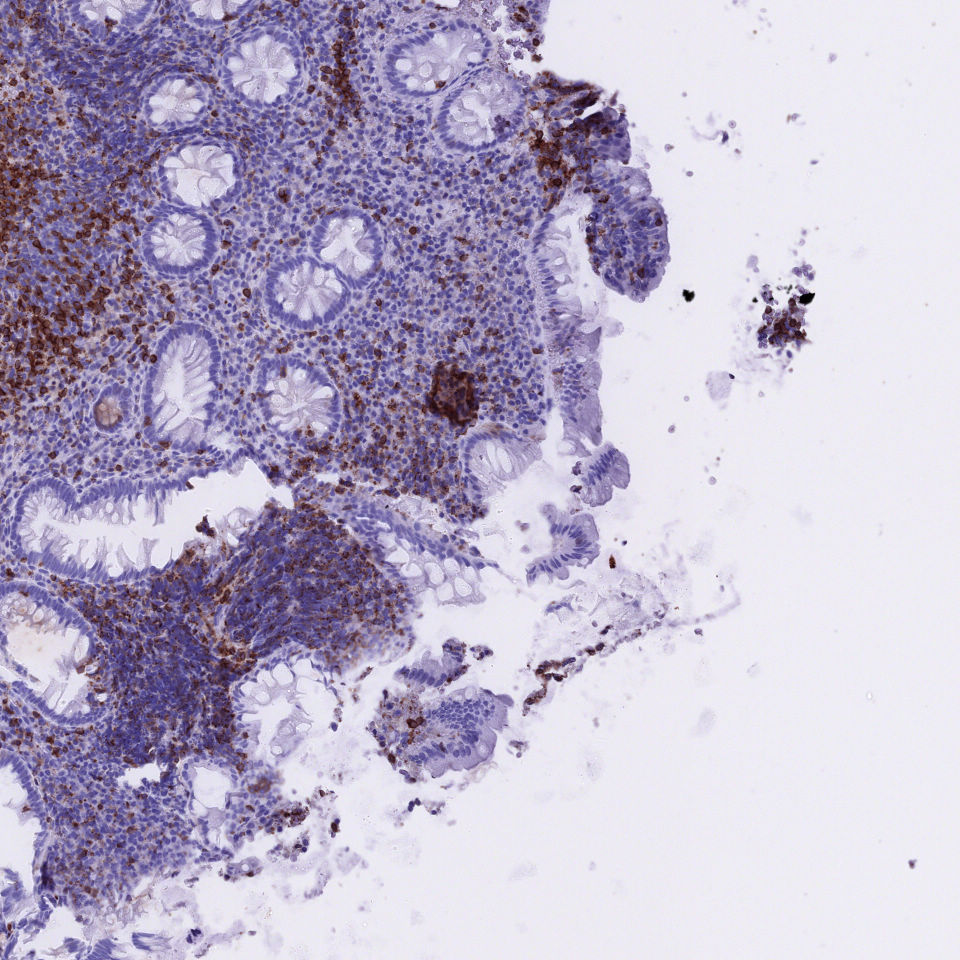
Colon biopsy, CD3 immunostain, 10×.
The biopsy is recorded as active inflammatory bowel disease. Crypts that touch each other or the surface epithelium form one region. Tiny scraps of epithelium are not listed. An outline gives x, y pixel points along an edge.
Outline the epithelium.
(65, 0) (71, 19) (91, 37) (107, 43) (116, 42) (141, 24) (155, 0)
(191, 75) (182, 72) (164, 74) (149, 85) (144, 96) (143, 115) (151, 126) (171, 132) (195, 125) (205, 115) (206, 92)
(181, 3) (191, 21) (201, 26) (211, 27) (225, 24) (238, 18) (251, 6) (254, 0) (181, 0)
(280, 30) (256, 29) (239, 38) (223, 56) (222, 82) (232, 95) (251, 107) (278, 107) (293, 97) (301, 83) (301, 52) (295, 40)
(394, 43) (382, 67) (392, 92) (423, 99) (448, 91) (434, 124) (448, 150) (477, 153) (519, 133) (527, 120) (529, 90) (513, 71) (492, 61) (494, 45) (480, 24) (456, 17)
(520, 0) (520, 11) (526, 22) (534, 28) (541, 27) (546, 21) (551, 0)
(606, 127) (590, 136) (595, 152) (591, 176) (625, 218) (630, 247) (612, 257) (602, 274) (609, 286) (639, 300) (658, 286) (670, 259) (668, 219) (646, 173) (629, 164) (626, 128)
(213, 138) (174, 145) (159, 158) (156, 174) (164, 200) (142, 235) (145, 259) (159, 272) (190, 274) (215, 255) (217, 234) (206, 212) (235, 199) (244, 170) (234, 150); excluding (181, 171) (193, 171) (197, 174) (195, 186) (197, 195) (200, 199) (198, 205) (187, 202) (177, 191) (179, 173)
(368, 214) (352, 207) (329, 209) (314, 228) (311, 252) (282, 260) (267, 271) (260, 285) (276, 318) (302, 330) (328, 324) (344, 310) (352, 293) (377, 275) (383, 264) (383, 240)
(567, 204) (559, 204) (545, 215) (529, 252) (563, 439) (571, 446) (570, 454) (584, 463) (577, 474) (578, 482) (570, 490) (577, 506) (562, 510) (548, 502) (540, 509) (548, 525) (551, 548) (527, 566) (525, 579) (530, 586) (541, 577) (549, 583) (567, 580) (571, 567) (586, 568) (600, 554) (599, 531) (594, 517) (581, 508) (605, 505) (614, 489) (625, 487) (630, 480) (626, 456) (611, 444) (601, 445) (603, 411) (598, 391) (603, 329) (596, 314) (568, 290) (574, 280) (563, 243) (571, 232) (557, 225) (574, 211)
(187, 322) (171, 328) (150, 358) (142, 427) (146, 439) (161, 448) (204, 454) (216, 437) (221, 354) (209, 330); excluding (179, 364) (182, 370) (182, 380) (183, 381) (182, 397) (184, 400) (187, 401) (190, 404) (190, 408) (188, 416) (186, 416) (175, 425) (171, 426) (170, 425) (171, 421) (183, 410) (174, 400) (168, 396) (164, 387) (167, 381) (168, 375) (173, 371) (175, 366) (177, 364)
(265, 360) (256, 375) (255, 394) (266, 425) (281, 438) (307, 450) (326, 448) (341, 420) (341, 398) (321, 370) (298, 357)
(278, 484) (265, 462) (255, 453) (245, 449) (239, 449) (227, 455) (214, 465) (191, 468) (174, 478) (151, 481) (115, 479) (94, 486) (80, 495) (70, 485) (57, 479) (39, 479) (30, 484) (16, 498) (9, 544) (13, 555) (18, 560) (44, 567) (59, 575) (108, 586) (139, 581) (148, 576) (167, 572) (177, 572) (198, 579) (237, 553) (246, 537) (261, 520) (261, 515) (249, 507) (237, 506) (225, 515) (223, 520) (215, 521) (215, 526) (212, 527) (214, 537) (202, 533) (207, 538) (205, 541) (196, 538) (185, 543) (176, 558) (172, 556) (171, 548) (169, 558) (161, 567) (151, 562) (152, 546) (148, 542) (143, 543) (135, 562) (128, 557) (120, 544) (115, 554) (122, 570) (116, 575) (109, 573) (112, 564) (106, 562) (109, 549) (104, 542) (95, 548) (94, 561) (88, 567) (89, 558) (87, 557) (84, 561) (81, 559) (84, 547) (82, 542) (74, 554) (70, 553) (65, 557) (65, 547) (71, 543) (70, 539) (47, 522) (39, 529) (41, 534) (38, 535) (32, 524) (41, 509) (45, 509) (51, 519) (63, 524) (97, 518) (109, 523) (120, 523) (125, 519) (131, 521) (134, 519) (133, 507) (138, 505) (140, 496) (144, 500) (147, 512) (153, 516) (156, 523) (160, 523) (164, 518) (165, 506) (172, 499) (172, 494) (194, 489) (191, 478) (206, 479) (211, 474) (220, 471) (233, 475) (241, 470) (247, 460) (251, 460) (262, 470) (271, 485) (277, 487)
(118, 384) (105, 387) (92, 406) (92, 419) (95, 425) (105, 432) (116, 431) (131, 417) (133, 404) (131, 393)
(336, 506) (373, 560) (395, 583) (414, 616) (419, 614) (428, 590) (437, 593) (446, 585) (451, 587) (448, 604) (467, 606) (482, 601) (480, 572) (498, 564) (476, 546) (459, 544) (425, 524) (406, 520) (380, 498) (355, 492)
(542, 434) (525, 436) (504, 428) (488, 427) (473, 433) (466, 440) (462, 459) (472, 507) (478, 518) (484, 518) (489, 513) (489, 499) (506, 482) (518, 479) (541, 458)
(1, 584) (0, 662) (16, 674) (16, 692) (66, 725) (83, 725) (101, 717) (111, 702) (115, 682) (107, 656) (88, 624) (32, 584); excluding (21, 624) (26, 624) (38, 632) (63, 635) (68, 629) (77, 632) (70, 651) (55, 662) (57, 669) (65, 678) (69, 678) (74, 672) (84, 676) (86, 681) (59, 712) (57, 706) (67, 684) (52, 680) (43, 691) (35, 690) (28, 684) (38, 685) (41, 683) (40, 680) (8, 651) (10, 645) (8, 636)
(466, 647) (451, 639) (443, 645) (439, 657) (427, 653) (412, 664) (399, 668) (393, 676) (408, 687) (444, 689) (466, 673)
(0, 749) (0, 769) (8, 769) (25, 793) (16, 804) (18, 819) (22, 823) (36, 819) (40, 828) (35, 832) (32, 842) (33, 855) (29, 864) (33, 885) (30, 893) (17, 872) (0, 866) (0, 875) (3, 876) (0, 880) (0, 959) (43, 959) (33, 950) (20, 955) (19, 949) (16, 951) (15, 948) (21, 934) (23, 944) (36, 937) (57, 905) (57, 900) (41, 889) (39, 863) (49, 836) (47, 812) (24, 763) (15, 754)
(311, 649) (302, 645) (286, 645) (278, 648) (263, 658) (232, 689) (230, 694) (233, 709) (231, 737) (243, 760) (241, 766) (236, 767) (220, 756) (208, 754) (193, 756) (184, 765) (182, 777) (190, 792) (189, 810) (203, 837) (208, 838) (211, 832) (219, 830) (224, 821) (224, 811) (217, 807) (208, 807) (201, 815) (196, 811) (194, 803) (196, 801) (195, 780) (198, 773) (197, 769) (205, 768) (219, 771) (228, 778) (232, 788) (236, 789) (246, 769) (266, 769) (270, 766) (263, 756) (257, 758) (255, 756) (260, 745) (259, 736) (262, 722) (260, 719) (245, 720) (244, 716) (246, 714) (257, 714) (258, 711) (254, 708) (255, 705) (267, 706) (280, 696) (292, 699) (297, 694) (299, 679) (294, 667) (302, 660) (307, 660) (317, 670) (323, 665) (322, 659)
(301, 711) (294, 711) (283, 719) (276, 728) (276, 732) (271, 739) (269, 746) (274, 752) (273, 755) (277, 761) (292, 754) (306, 738) (306, 734) (297, 729) (300, 724) (308, 723) (307, 718)
(512, 699) (471, 684) (427, 702) (420, 718) (429, 740) (404, 755) (406, 780) (421, 781) (425, 771) (438, 778) (448, 771) (490, 765)
(50, 954) (55, 958) (61, 955) (72, 955) (73, 959) (136, 959) (127, 953) (127, 946) (132, 946) (141, 951) (153, 951) (155, 948) (159, 948) (165, 952) (172, 947) (170, 939) (159, 934) (133, 932) (129, 942) (120, 942) (112, 931) (108, 931) (92, 945) (87, 945) (74, 937) (66, 937) (62, 944) (53, 949)
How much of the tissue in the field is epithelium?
About 30%.